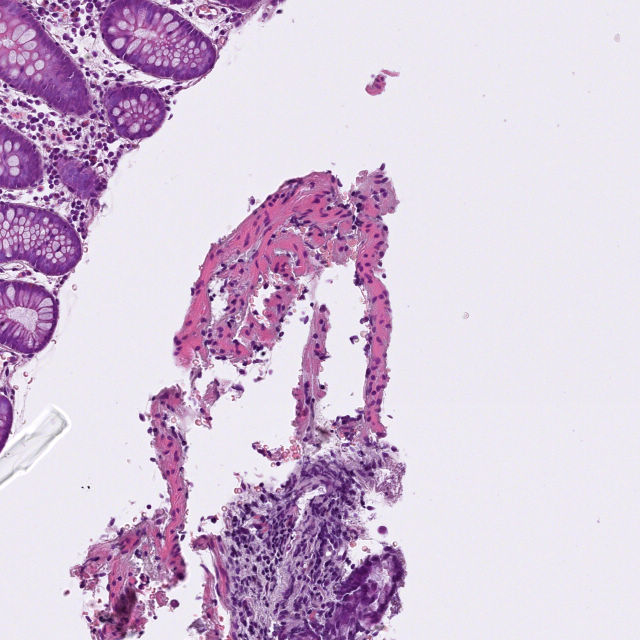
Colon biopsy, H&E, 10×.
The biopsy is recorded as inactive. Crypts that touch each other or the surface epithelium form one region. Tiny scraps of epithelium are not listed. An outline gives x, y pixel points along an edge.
Epithelium makes up about 25% of the tissue, in 9 regions, 7 cut by the border.
Epithelium:
0,121 0,187 25,189 42,176 41,155 31,141
0,0 0,79 59,112 86,114 91,95 71,57 15,0
102,17 108,49 147,75 185,82 207,75 217,61 213,42 199,28 156,2 118,0
112,88 105,96 108,120 118,134 141,142 161,128 168,110 159,93 143,85
0,201 0,265 26,263 48,276 61,276 74,269 82,258 83,245 73,226 52,210
60,166 59,177 72,193 80,198 89,200 100,196 104,191 106,182 95,170 86,164 69,159
0,280 0,345 28,355 42,351 56,331 59,301 39,284
0,394 0,455 11,434 15,412 10,401
402,559 390,552 372,555 339,587 325,620 288,622 272,639 356,639 377,622 402,585